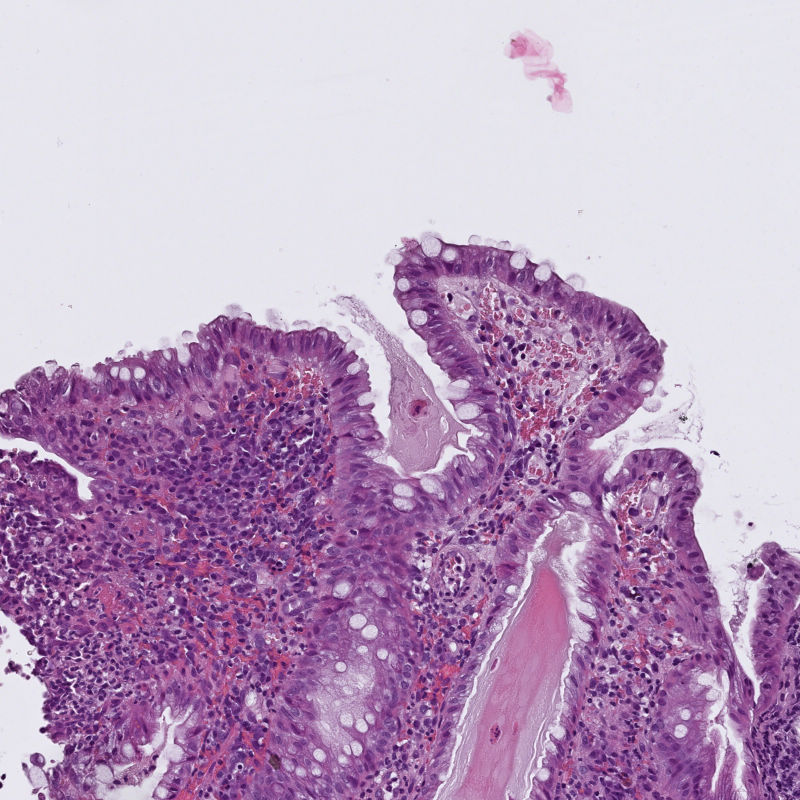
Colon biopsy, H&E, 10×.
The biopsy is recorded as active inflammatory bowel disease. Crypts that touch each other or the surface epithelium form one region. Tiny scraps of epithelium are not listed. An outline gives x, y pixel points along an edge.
Epithelium makes up about 40% of the tissue, in 2 regions, 2 cut by the border.
Epithelium:
0,397 0,434 34,442 83,471 98,503 112,490 112,479 47,431 45,419 81,406 127,404 147,410 193,402 220,380 233,344 321,377 330,391 330,419 339,448 336,487 327,507 334,535 318,562 324,592 305,651 268,722 243,799 354,799 401,735 402,712 419,668 416,558 434,529 447,526 452,513 490,486 511,444 489,374 447,307 441,282 498,281 559,308 607,341 623,361 623,372 571,431 557,487 530,506 497,548 496,590 469,639 446,653 446,708 422,779 410,788 408,799 434,799 444,783 475,680 519,598 536,543 551,529 550,547 556,551 586,525 587,541 575,566 576,595 591,612 576,612 586,627 584,635 577,635 569,604 559,607 561,666 570,682 563,690 561,734 542,729 527,774 527,799 555,799 568,760 582,741 593,737 584,717 586,683 601,647 618,551 606,501 651,485 666,489 667,528 684,580 675,611 677,630 699,647 666,675 656,698 653,731 665,797 761,799 751,725 779,689 788,616 799,598 799,561 775,543 759,553 765,573 750,635 756,688 735,655 696,537 694,508 702,485 691,461 673,448 640,449 612,473 617,455 592,447 654,394 663,373 663,350 633,311 576,289 548,263 528,257 518,263 513,250 441,239 435,252 415,242 400,254 393,295 410,328 457,393 448,401 470,429 459,452 439,472 402,477 387,463 384,435 368,399 372,387 366,364 323,327 282,331 221,314 186,344 184,356 175,348 98,364 91,376 64,368 52,373 38,369; excluding 726,715 729,718 729,723 735,736 742,743 743,746 741,757 744,761 744,765 742,768 741,781 746,792 746,796 744,798 741,796 740,790 737,788 735,782 737,765 739,759 736,750 729,743 724,746 719,731 713,727 714,724 722,725 725,722
204,702 185,681 159,685 124,720 52,770 47,799 105,799 99,796 100,769 111,775 108,788 130,781 137,763 159,757 169,741 179,755 167,759 150,798 181,799 207,734